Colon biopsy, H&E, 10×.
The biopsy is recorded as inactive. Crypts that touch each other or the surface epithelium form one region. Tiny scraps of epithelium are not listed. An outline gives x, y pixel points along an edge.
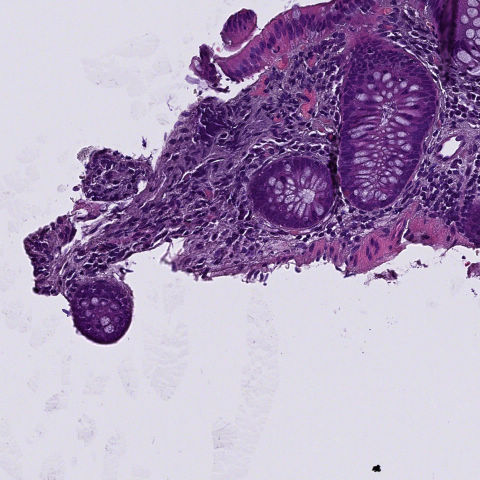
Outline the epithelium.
(479, 0) (332, 0) (296, 5) (257, 35) (254, 11) (244, 9) (233, 15) (220, 34) (228, 54) (215, 55) (202, 45) (190, 63) (194, 73) (215, 88) (222, 81) (244, 82) (305, 41) (338, 28) (359, 30) (344, 53) (341, 181) (312, 157) (286, 156) (266, 166) (251, 182) (248, 191) (257, 213) (273, 224) (302, 231) (332, 211) (340, 186) (353, 205) (367, 212) (395, 202) (422, 159) (439, 93) (419, 60) (373, 28) (389, 9) (411, 7) (436, 27) (446, 66) (479, 80)
(475, 204) (463, 215) (458, 223) (458, 228) (468, 242) (479, 248) (479, 204)
(86, 281) (70, 294) (70, 310) (76, 327) (98, 344) (118, 341) (129, 329) (134, 312) (129, 291) (107, 279)
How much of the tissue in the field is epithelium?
About 35%.